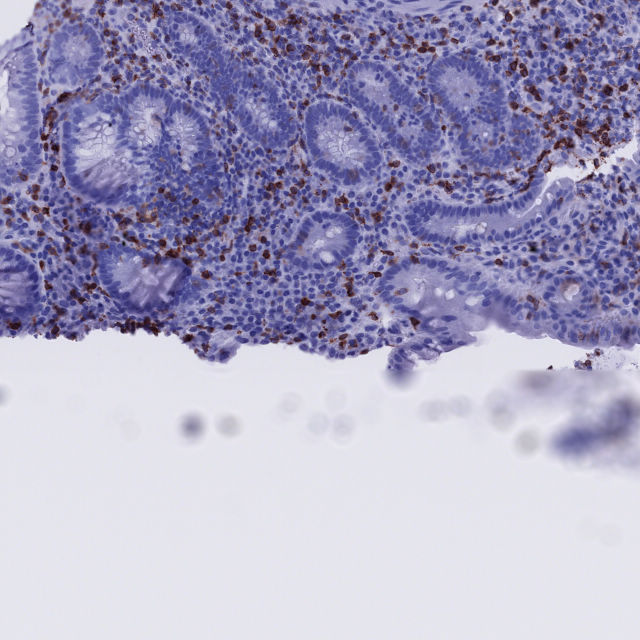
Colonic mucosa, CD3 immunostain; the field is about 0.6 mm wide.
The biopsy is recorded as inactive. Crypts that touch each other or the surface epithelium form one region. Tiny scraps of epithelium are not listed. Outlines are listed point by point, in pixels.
Epithelium:
(25, 34) (0, 48) (0, 75) (8, 72) (7, 97) (16, 110) (13, 118) (0, 115) (0, 182) (5, 185) (30, 181) (42, 165) (39, 67)
(84, 23) (65, 26) (53, 39) (50, 71) (61, 85) (92, 82) (103, 61) (104, 49) (98, 35)
(63, 125) (65, 174) (91, 200) (132, 209) (165, 185) (208, 204) (220, 200) (225, 176) (208, 119) (162, 88) (140, 83) (125, 93) (90, 94)
(173, 16) (165, 27) (165, 39) (206, 77) (245, 133) (269, 148) (285, 146) (293, 136) (295, 119) (275, 86) (246, 68) (202, 20) (186, 12)
(313, 106) (306, 114) (305, 136) (314, 164) (346, 186) (374, 179) (382, 154) (370, 130) (343, 105)
(352, 65) (345, 76) (352, 102) (404, 162) (414, 168) (431, 164) (440, 149) (441, 125) (426, 99) (384, 65) (373, 61)
(430, 67) (429, 90) (453, 127) (460, 155) (473, 170) (504, 170) (534, 156) (540, 147) (538, 132) (525, 116) (510, 111) (502, 83) (481, 60) (455, 53)
(0, 243) (0, 332) (15, 335) (37, 311) (42, 281) (31, 261)
(95, 254) (99, 278) (108, 294) (131, 312) (164, 315) (191, 304) (202, 293) (201, 280) (175, 253) (148, 253) (122, 243) (106, 243)
(355, 220) (340, 212) (314, 213) (300, 224) (288, 247) (288, 259) (302, 272) (343, 268) (358, 246) (359, 227)
(375, 290) (386, 308) (408, 318) (426, 335) (390, 355) (386, 371) (397, 385) (413, 379) (420, 361) (436, 361) (470, 344) (476, 332) (492, 325) (530, 339) (547, 336) (572, 347) (614, 347) (620, 351) (639, 345) (639, 319) (604, 316) (597, 296) (580, 275) (555, 277) (538, 291) (527, 293) (471, 266) (411, 255) (394, 260)
(574, 188) (567, 179) (548, 185) (541, 176) (528, 183) (517, 196) (499, 203) (463, 205) (421, 200) (405, 211) (405, 226) (421, 241) (435, 245) (505, 243) (530, 233) (566, 209) (574, 199)
Epithelium makes up about 35% of the tissue, in 12 regions, 3 cut by the border.